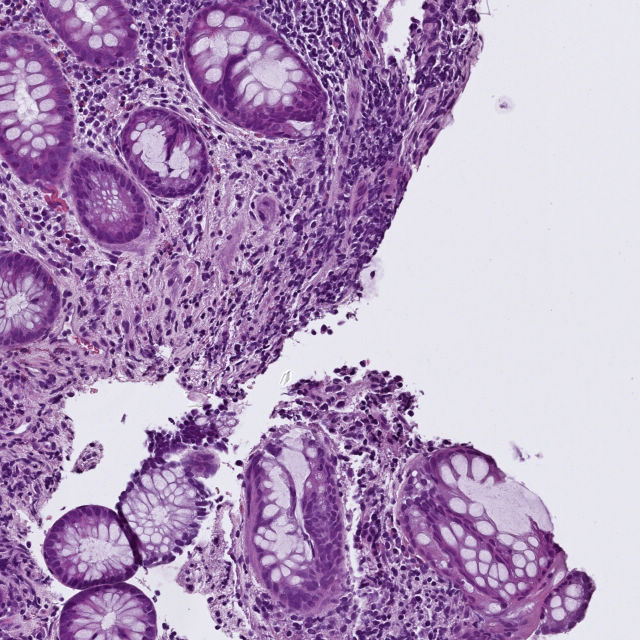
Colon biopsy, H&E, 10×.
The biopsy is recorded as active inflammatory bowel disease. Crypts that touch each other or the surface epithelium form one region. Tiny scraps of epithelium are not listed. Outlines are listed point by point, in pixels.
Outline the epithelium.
9,33 0,38 0,151 22,179 54,185 68,167 74,144 71,94 58,65 38,40; excluding 21,83 26,85 25,90 35,103 38,110 36,117 30,121 27,121 25,116 20,115 18,111 19,106 16,102 16,96
36,0 49,24 83,61 117,68 134,57 138,35 120,0
135,112 120,138 132,171 151,192 164,198 194,193 211,169 206,144 195,126 160,107
193,19 186,65 222,117 270,139 299,139 326,126 328,98 314,70 254,12 257,0 216,2; excluding 292,64 290,67 286,67 284,69 285,79 279,88 270,86 260,78 260,75 265,71 277,67 282,62 290,62
396,0 388,1 386,6 380,12 379,16 376,18 371,28 373,36 383,42 386,42 388,40 387,26 392,22 393,19 390,9
0,251 0,350 12,350 46,335 62,300 53,277 37,260
84,156 70,175 71,196 80,223 100,243 121,246 136,240 147,223 145,196 125,172 108,160
235,410 213,410 204,403 204,413 193,409 174,435 147,431 154,455 133,475 116,507 80,506 53,525 43,546 45,562 61,583 78,591 61,612 59,639 156,639 155,607 129,580 140,569 171,563 198,536 210,503 203,480 219,466 208,449 227,451 239,421
281,428 246,471 246,560 280,602 301,613 320,611 347,576 342,495 319,438 293,439
413,461 397,518 414,550 453,582 472,616 457,639 556,635 583,620 595,586 568,566 550,532 534,521 525,531 505,531 484,508 473,512 462,480 501,482 491,456 464,444
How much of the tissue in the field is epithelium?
About 35%.